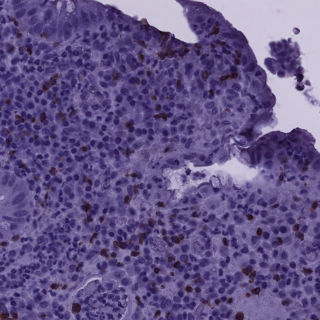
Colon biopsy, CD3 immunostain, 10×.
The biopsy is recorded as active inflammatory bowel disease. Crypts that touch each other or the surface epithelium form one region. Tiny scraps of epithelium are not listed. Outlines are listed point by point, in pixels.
Epithelium:
14,16 27,32 49,41 65,41 83,32 130,21 117,7 97,0 11,0
177,0 184,8 187,21 197,39 221,41 231,47 246,77 248,103 252,108 237,135 223,134 217,147 204,152 184,152 154,160 147,181 147,195 151,203 179,210 196,207 228,193 237,193 243,188 243,181 240,176 223,169 227,163 236,160 252,169 272,174 278,170 280,155 288,149 301,149 309,164 310,175 319,180 319,152 315,148 315,139 305,129 295,128 288,133 262,132 264,127 273,123 276,99 267,83 266,72 280,77 290,75 299,78 303,75 299,51 286,39 272,41 269,45 271,56 264,61 263,68 258,64 245,35 219,12 198,1
0,170 0,243 16,237 25,229 32,216 33,202 22,179 11,172
132,281 119,270 88,276 69,295 68,319 133,319
Epithelium makes up about 20% of the tissue, in 4 regions, 4 cut by the border.